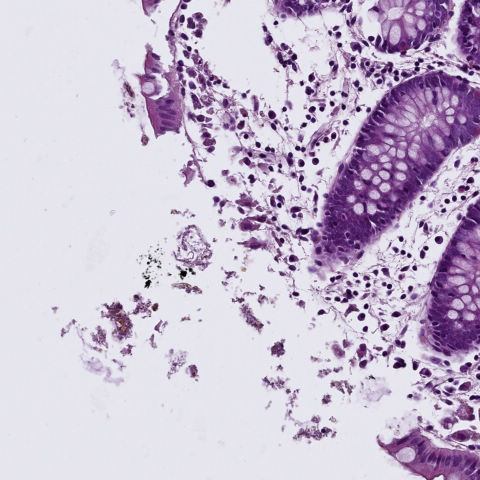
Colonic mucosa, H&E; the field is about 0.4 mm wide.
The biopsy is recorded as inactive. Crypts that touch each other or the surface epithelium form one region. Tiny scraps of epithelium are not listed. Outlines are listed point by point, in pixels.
Epithelium:
(150, 55) (146, 58) (144, 70) (139, 77) (140, 92) (146, 103) (150, 124) (159, 137) (167, 132) (178, 133) (183, 124) (183, 102) (179, 85) (173, 76) (163, 70) (155, 57)
(279, 9) (290, 18) (311, 17) (321, 13) (331, 0) (280, 0)
(478, 90) (437, 71) (405, 81) (383, 97) (362, 124) (350, 160) (325, 197) (313, 271) (356, 261) (449, 157) (479, 136)
(373, 45) (391, 55) (420, 47) (449, 21) (451, 0) (378, 0) (371, 9) (380, 26)
(466, 0) (457, 24) (456, 43) (468, 60) (479, 65) (479, 0)
(479, 199) (469, 207) (430, 284) (422, 340) (445, 356) (465, 355) (479, 347)
(386, 446) (389, 455) (402, 467) (425, 479) (479, 479) (479, 456) (440, 447) (417, 431)
Epithelium makes up about 30% of the tissue, in 7 regions, 6 cut by the border.